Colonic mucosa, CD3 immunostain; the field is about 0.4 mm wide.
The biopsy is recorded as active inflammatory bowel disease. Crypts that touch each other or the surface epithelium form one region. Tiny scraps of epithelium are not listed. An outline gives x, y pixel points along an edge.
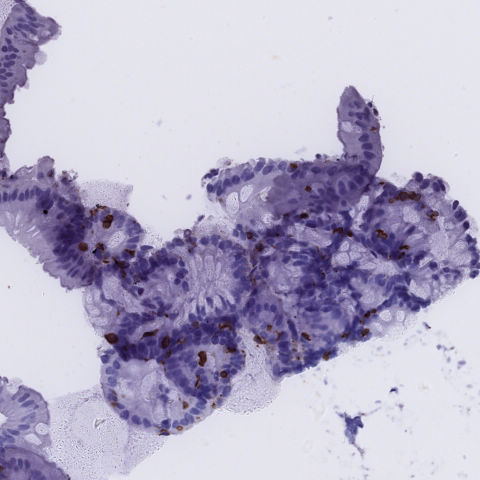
Epithelium makes up about 85% of the tissue, in 2 regions, 2 cut by the border.
Epithelium:
(0, 23) (0, 229) (81, 293) (104, 341) (103, 399) (130, 432) (182, 435) (259, 380) (382, 339) (479, 276) (472, 221) (447, 182) (380, 177) (381, 124) (353, 86) (336, 110) (338, 158) (227, 171) (205, 193) (232, 229) (197, 223) (155, 250) (137, 218) (90, 201) (51, 158) (6, 164) (7, 107) (60, 30) (28, 0)
(0, 375) (0, 479) (71, 479) (52, 456) (53, 414) (47, 400) (32, 387)